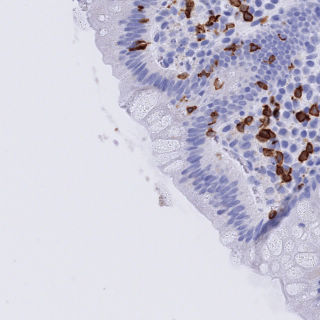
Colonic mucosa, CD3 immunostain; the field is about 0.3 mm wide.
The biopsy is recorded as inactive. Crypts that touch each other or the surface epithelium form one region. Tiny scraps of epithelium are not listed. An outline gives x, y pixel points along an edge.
Epithelium makes up about 65% of the tissue, in 1 region, 1 cut by the border.
Epithelium:
72,0 119,80 121,108 154,145 159,171 211,223 231,258 276,280 291,312 319,319 319,168 262,218 245,176 216,147 219,127 319,44 319,5 284,9 186,73 163,69 153,54 152,19 164,0